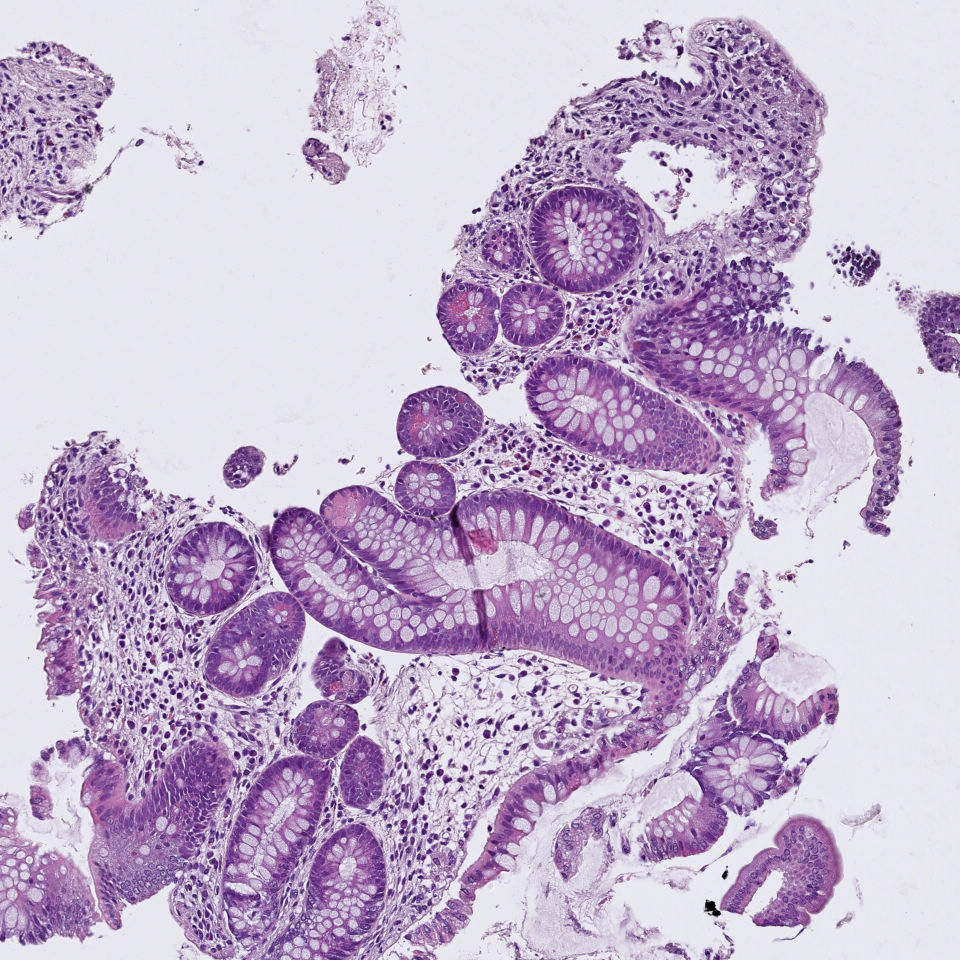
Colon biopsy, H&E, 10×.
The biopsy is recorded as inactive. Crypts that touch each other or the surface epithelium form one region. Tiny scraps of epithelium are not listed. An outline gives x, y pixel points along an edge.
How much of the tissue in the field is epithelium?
About 45%.
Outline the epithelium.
494,228 485,235 481,243 482,259 488,266 501,272 519,267 525,259 525,253 517,233 513,229 504,227
568,186 550,193 532,211 528,238 544,277 564,291 584,295 618,282 636,264 645,241 632,207 622,197
436,308 447,341 467,356 486,352 500,330 507,340 525,348 549,342 566,317 560,297 534,283 516,285 501,297 473,282 457,283 441,296
525,383 531,411 584,453 640,472 704,474 725,460 721,443 699,419 604,362 574,354 548,357
629,325 627,341 634,359 650,377 688,399 741,414 767,436 773,460 760,489 765,501 795,486 807,473 809,462 797,459 796,454 808,450 807,428 801,420 808,397 826,395 848,404 866,424 877,457 861,516 871,533 885,537 891,533 883,520 890,515 887,507 900,484 903,422 899,406 877,373 864,362 848,361 842,353 833,357 826,373 816,379 810,376 811,366 825,348 818,344 810,348 812,338 800,328 765,321 765,315 778,307 787,283 771,263 752,257 733,262 689,298 650,306
934,295 923,304 919,315 922,341 937,370 946,373 955,368 959,373 959,343 955,338 959,335 959,296
101,467 89,475 84,498 96,535 102,540 116,541 139,528 139,511 131,503 120,474
448,386 412,394 399,412 397,436 416,458 394,485 403,512 379,492 352,485 329,495 317,513 293,507 276,520 264,541 288,591 261,596 220,628 206,653 209,681 234,698 256,695 290,666 310,615 394,653 541,653 644,685 648,700 642,716 605,735 593,754 547,763 510,788 458,896 416,930 429,950 401,959 433,959 432,950 468,924 476,891 507,870 503,860 515,857 511,848 547,807 654,748 681,723 742,639 749,573 737,576 727,594 730,614 708,619 690,644 685,587 660,559 518,489 456,504 453,476 427,459 467,449 485,416 468,394; excluding 306,565 311,564 318,566 322,572 324,572 327,577 336,586 347,593 347,597 344,599 329,591 323,584 318,583 312,577 306,568; excluding 552,567 549,578 520,579 469,592 452,586 438,571 441,564 473,565 481,556 494,554 501,543 523,543 538,553 545,551
258,448 252,445 241,446 229,456 222,469 222,476 229,488 244,488 262,473 266,459
31,542 27,545 26,557 33,568 43,571 35,598 50,602 55,609 53,612 41,611 37,615 37,621 45,625 41,630 37,649 46,653 46,695 49,700 75,693 83,681 70,629 70,614 74,606 39,546
225,522 199,525 170,555 166,589 190,614 203,617 235,606 251,587 258,569 254,547 239,530
776,634 760,632 753,658 717,697 686,764 700,796 690,794 651,822 641,848 644,858 659,862 704,853 723,835 729,811 746,816 800,783 801,767 784,769 785,746 823,720 833,724 839,699 830,687 797,704 768,684 760,670 780,650
751,524 751,531 759,539 765,540 777,534 777,526 771,520 764,519 761,517
226,750 205,742 183,748 138,801 125,797 122,767 75,737 44,751 45,763 55,753 68,765 91,760 80,799 93,823 87,861 94,888 68,857 39,854 40,846 18,832 18,814 0,806 0,941 15,936 33,945 55,935 83,941 96,922 120,929 123,909 154,895 164,875 205,841 232,778
338,640 324,647 312,668 324,698 310,704 295,723 297,746 306,755 280,760 260,775 230,835 221,909 228,928 244,944 256,945 273,930 282,890 317,829 331,775 323,761 345,747 361,723 354,705 367,696 369,683 361,672 346,666
365,737 346,752 339,776 342,797 355,808 375,802 382,795 386,761 380,747
32,785 30,787 29,799 31,814 40,821 50,819 53,803 48,790 41,785
370,830 347,826 322,846 294,924 261,959 353,959 380,917 389,877 382,846
616,812 607,814 602,807 587,807 557,833 550,855 563,882 568,883 578,873 583,849 589,840 602,840 605,824 611,828 618,825 619,815
829,830 813,817 790,819 775,836 773,845 740,870 720,908 742,914 757,890 777,871 782,873 783,885 753,922 763,928 807,925 811,916 831,899 843,873 842,859